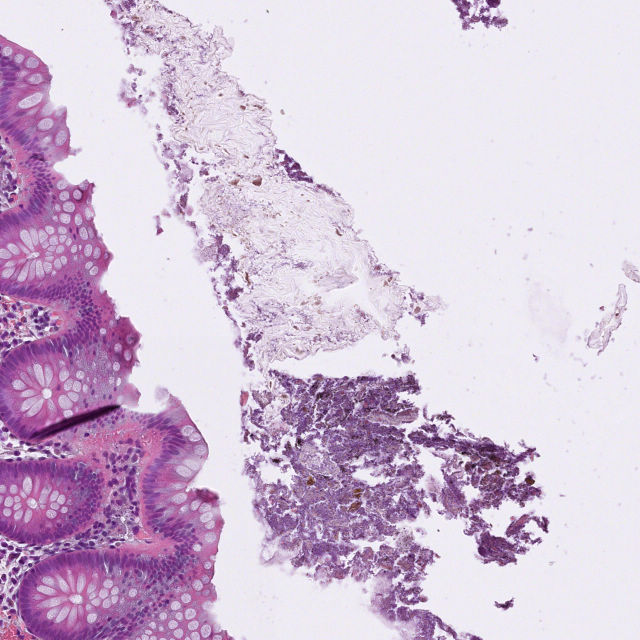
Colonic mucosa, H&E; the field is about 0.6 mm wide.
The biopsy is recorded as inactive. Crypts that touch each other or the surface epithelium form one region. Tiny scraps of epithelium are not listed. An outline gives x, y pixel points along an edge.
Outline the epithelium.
0,33 0,131 23,180 21,200 0,215 0,293 62,318 57,333 1,362 0,418 29,442 133,436 149,449 140,498 150,544 44,560 21,583 21,617 41,639 234,639 207,609 224,524 218,497 192,486 207,443 175,398 156,413 132,409 140,337 100,284 111,255 94,223 94,189 53,168 71,147 65,115 50,109 51,75
101,465 86,456 0,459 0,533 40,546 87,526 107,495
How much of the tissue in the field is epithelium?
About 35%.